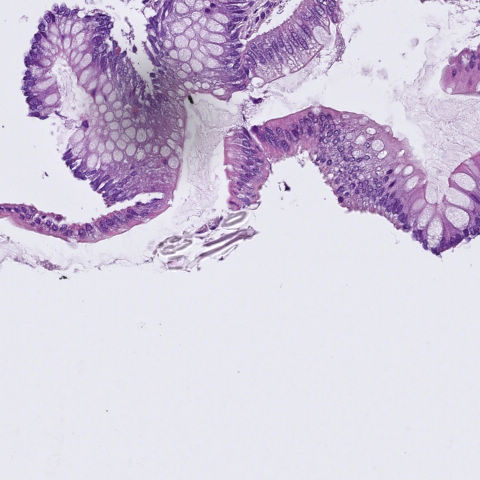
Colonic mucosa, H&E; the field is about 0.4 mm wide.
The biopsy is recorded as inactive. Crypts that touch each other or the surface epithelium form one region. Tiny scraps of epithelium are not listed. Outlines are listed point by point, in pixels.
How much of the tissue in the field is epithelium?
About 65%.
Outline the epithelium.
339,3 304,0 282,24 244,45 242,33 256,0 164,0 148,21 153,70 147,79 120,48 103,11 65,6 50,11 24,60 22,89 31,115 43,119 59,113 62,88 52,68 64,60 90,100 63,155 74,176 88,180 109,207 140,194 161,196 84,223 68,223 24,203 0,203 0,219 68,243 92,244 163,213 182,172 186,104 197,95 226,101 255,80 305,65 323,45 316,30 328,32 339,21
224,138 223,165 233,201 258,200 275,162 308,154 343,206 384,217 436,255 479,234 479,151 448,179 448,186 467,200 459,204 446,196 431,201 427,174 405,143 356,113 311,107 234,127
479,45 475,49 465,48 449,59 441,75 443,89 460,96 479,97